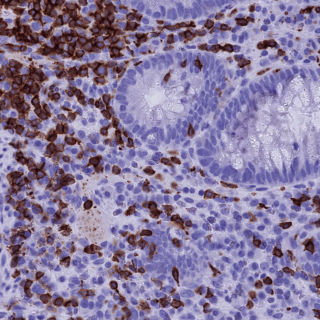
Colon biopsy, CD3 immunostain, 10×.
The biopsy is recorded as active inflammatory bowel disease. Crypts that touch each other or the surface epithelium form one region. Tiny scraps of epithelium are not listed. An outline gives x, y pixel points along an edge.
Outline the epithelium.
116,87 121,123 150,149 176,149 204,130 197,161 225,184 319,180 319,65 275,69 234,94 224,59 172,49 135,63
130,5 136,11 153,20 181,21 196,19 202,16 205,16 215,10 226,9 235,5 241,5 254,1 263,0 128,0
145,239 144,270 155,281 172,286 198,283 212,268 207,251 189,247 167,231 156,229
319,231 303,242 301,257 297,263 298,275 319,293
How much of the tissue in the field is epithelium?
About 25%.